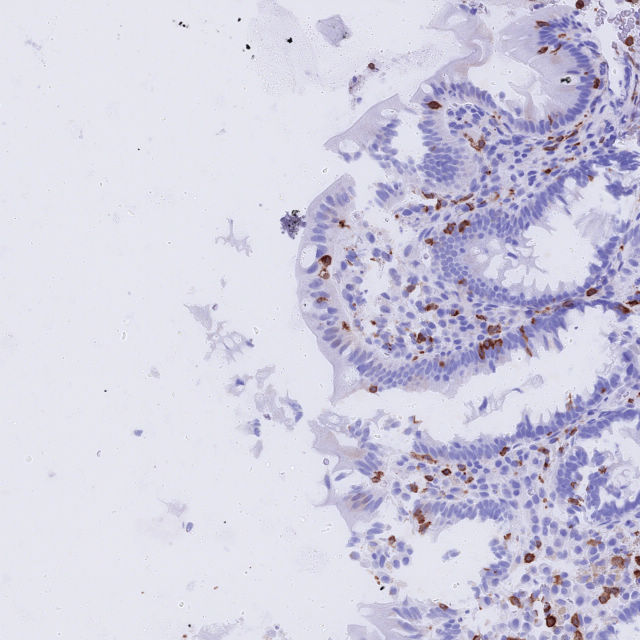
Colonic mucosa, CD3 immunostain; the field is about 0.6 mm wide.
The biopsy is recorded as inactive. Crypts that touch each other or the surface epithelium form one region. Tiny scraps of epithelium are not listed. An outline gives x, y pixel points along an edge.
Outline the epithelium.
(572, 6) (556, 0) (448, 0) (428, 26) (452, 32) (464, 53) (425, 79) (408, 103) (396, 93) (330, 138) (327, 150) (346, 163) (366, 152) (387, 177) (392, 175) (374, 184) (370, 202) (390, 211) (407, 194) (434, 200) (459, 191) (473, 175) (472, 151) (446, 125) (445, 112) (452, 104) (482, 107) (529, 137) (568, 129) (588, 110) (600, 85) (593, 58) (552, 35) (555, 28) (581, 27); excluding (401, 111) (421, 116) (417, 126) (421, 131) (423, 145) (427, 151) (418, 164) (410, 156) (404, 162) (395, 158) (398, 150) (391, 146) (393, 138) (398, 134) (396, 128) (401, 124) (398, 118); excluding (469, 69) (485, 65) (493, 53) (498, 52) (500, 56) (527, 65) (538, 76) (528, 84) (525, 101) (522, 103) (519, 99) (507, 99) (504, 91) (492, 95) (488, 90) (475, 85) (468, 77); excluding (480, 15) (484, 14) (487, 17) (490, 15) (490, 11) (487, 8) (489, 5) (498, 7) (506, 6) (509, 8) (508, 15) (512, 18) (512, 21) (507, 26) (494, 33) (480, 18)
(639, 152) (623, 149) (585, 159) (516, 207) (487, 207) (441, 229) (426, 228) (418, 235) (416, 241) (430, 254) (432, 273) (468, 299) (513, 309) (553, 308) (500, 337) (447, 356) (415, 356) (405, 361) (391, 359) (365, 344) (354, 332) (332, 282) (335, 249) (341, 234) (349, 228) (349, 217) (355, 209) (354, 179) (342, 175) (306, 209) (300, 222) (303, 231) (294, 269) (298, 309) (315, 336) (318, 349) (332, 366) (333, 390) (329, 401) (334, 406) (360, 390) (377, 396) (393, 388) (418, 393) (430, 390) (452, 398) (472, 376) (495, 373) (498, 366) (511, 362) (513, 352) (522, 350) (529, 360) (539, 357) (539, 347) (546, 351) (562, 351) (564, 345) (559, 331) (568, 331) (572, 311) (583, 316) (587, 308) (599, 307) (603, 314) (611, 311) (615, 318) (611, 330) (604, 334) (611, 362) (596, 376) (592, 391) (570, 393) (564, 409) (550, 411) (546, 421) (541, 413) (538, 421) (533, 423) (531, 411) (523, 410) (511, 434) (482, 433) (472, 440) (456, 435) (444, 443) (435, 440) (426, 428) (420, 429) (420, 422) (414, 420) (403, 429) (405, 436) (413, 436) (411, 449) (396, 455) (391, 446) (371, 440) (372, 423) (377, 425) (383, 416) (381, 412) (364, 421) (359, 417) (351, 423) (346, 415) (326, 409) (310, 421) (313, 448) (322, 455) (337, 458) (333, 470) (340, 473) (340, 478) (347, 476) (345, 471) (348, 469) (369, 478) (368, 483) (353, 485) (347, 493) (339, 494) (327, 473) (322, 480) (327, 491) (324, 504) (335, 506) (350, 533) (347, 547) (359, 544) (362, 549) (367, 545) (368, 554) (362, 557) (352, 550) (349, 558) (358, 561) (380, 583) (388, 584) (388, 593) (393, 599) (386, 603) (360, 603) (359, 609) (370, 610) (364, 617) (375, 628) (368, 632) (365, 625) (351, 624) (347, 628) (351, 639) (461, 639) (465, 629) (463, 622) (467, 610) (454, 608) (450, 602) (421, 601) (407, 595) (402, 600) (397, 599) (403, 584) (390, 574) (401, 565) (409, 565) (414, 550) (400, 537) (391, 535) (376, 539) (386, 526) (371, 522) (378, 516) (380, 505) (397, 492) (396, 484) (387, 475) (390, 467) (401, 469) (409, 461) (432, 465) (482, 465) (504, 455) (515, 445) (558, 435) (605, 396) (639, 379) (639, 359) (633, 344) (636, 333) (630, 310) (616, 300) (581, 298) (582, 292) (603, 278) (617, 252) (639, 230) (631, 219) (619, 219) (617, 212) (595, 209) (580, 219) (578, 225) (582, 228) (582, 236) (590, 238) (594, 260) (587, 265) (588, 274) (581, 284) (574, 280) (560, 281) (555, 290) (548, 284) (540, 290) (534, 279) (526, 286) (523, 275) (518, 282) (503, 284) (507, 270) (523, 265) (528, 274) (531, 269) (540, 269) (535, 263) (533, 245) (527, 244) (531, 238) (524, 233) (531, 226) (549, 230) (549, 214) (553, 210) (570, 217) (573, 205) (583, 198) (580, 190) (600, 175) (606, 182) (605, 191) (616, 202) (622, 197) (636, 196) (639, 177) (633, 174) (639, 168)
(400, 503) (396, 508) (397, 514) (394, 518) (399, 522) (409, 522) (413, 530) (421, 536) (430, 534) (436, 537) (444, 529) (464, 519) (472, 521) (477, 518) (482, 523) (490, 519) (498, 525) (497, 532) (501, 532) (502, 535) (500, 537) (495, 535) (488, 543) (496, 561) (490, 562) (480, 570) (479, 583) (473, 581) (470, 583) (478, 606) (481, 608) (492, 606) (495, 603) (495, 594) (500, 584) (509, 580) (510, 574) (521, 563) (522, 556) (529, 547) (524, 520) (519, 509) (504, 500) (494, 498) (478, 501) (448, 501) (422, 496) (412, 503) (411, 509) (407, 510)
(505, 396) (502, 394) (495, 397) (493, 394) (484, 396) (476, 407) (472, 403) (470, 405) (471, 412) (467, 416) (466, 421) (469, 423) (480, 416) (486, 416) (489, 413) (498, 410) (505, 400)
(639, 408) (609, 411) (577, 431) (566, 455) (555, 467) (551, 484) (554, 506) (581, 502) (597, 524) (619, 520) (639, 507) (639, 488) (636, 491) (630, 488) (632, 481) (628, 474) (632, 470) (632, 478) (639, 479) (639, 470) (631, 460) (623, 458) (616, 444) (613, 451) (594, 447) (589, 456) (580, 444) (589, 439) (596, 442) (604, 431) (613, 434) (612, 425) (623, 422) (618, 430) (621, 435) (639, 445)
(639, 598) (614, 610) (607, 617) (593, 639) (618, 639) (620, 631) (616, 625) (619, 623) (633, 624) (639, 616)
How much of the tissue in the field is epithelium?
About 55%.